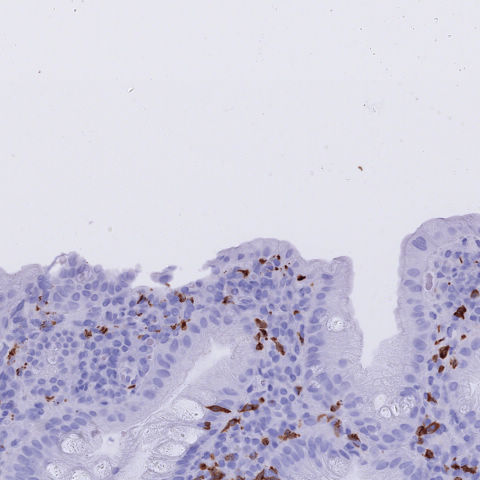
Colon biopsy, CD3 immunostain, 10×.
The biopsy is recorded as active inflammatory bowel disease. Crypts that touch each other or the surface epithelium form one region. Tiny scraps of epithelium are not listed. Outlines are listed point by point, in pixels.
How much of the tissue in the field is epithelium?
About 60%.
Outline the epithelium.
137,273 132,269 110,272 90,264 76,251 61,252 49,264 25,264 14,272 0,266 0,341 18,304 47,305 74,313 104,297 131,291
479,216 445,219 433,231 419,230 403,244 393,310 397,332 381,342 366,366 361,361 364,333 350,297 355,273 346,255 307,260 290,243 270,238 223,248 200,270 215,274 237,264 271,260 312,287 304,331 303,384 320,408 344,411 361,435 359,445 325,432 297,436 269,460 257,479 346,479 354,473 359,479 432,479 424,463 405,447 426,413 425,374 434,341 424,292 428,256 453,240 479,237
254,318 228,301 207,307 156,353 128,400 47,419 5,479 124,479 140,459 137,479 186,479 262,369
77,330 58,329 36,336 15,361 15,382 45,399 74,386 81,369 81,336
458,347 448,363 444,378 447,405 470,432 479,434 479,336